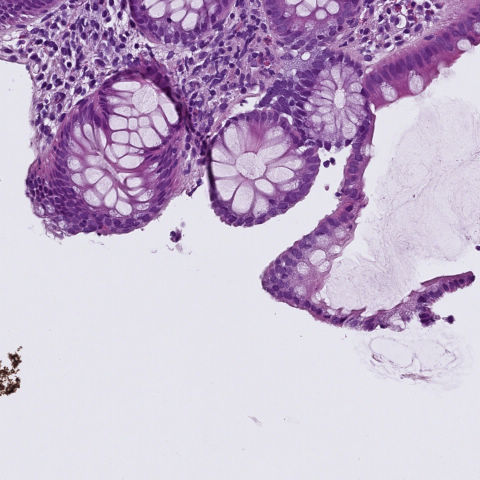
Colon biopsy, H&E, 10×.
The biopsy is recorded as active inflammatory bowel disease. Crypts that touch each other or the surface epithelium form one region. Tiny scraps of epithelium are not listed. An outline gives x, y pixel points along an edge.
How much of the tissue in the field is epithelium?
About 55%.
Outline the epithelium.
0,35 37,18 63,0 0,0
160,64 131,63 69,115 30,167 25,194 53,229 70,236 127,234 158,217 180,190 186,108
128,0 130,15 141,34 168,46 185,46 205,35 234,1
263,0 285,65 263,107 231,118 205,148 214,211 235,227 261,225 308,194 321,150 349,147 337,208 265,270 262,286 278,301 340,328 369,332 413,317 434,324 433,305 471,285 473,273 425,281 405,303 371,315 335,307 322,291 367,203 364,174 376,112 421,94 442,69 479,45 479,0 446,0 456,8 444,26 375,65 328,48 353,22 361,0